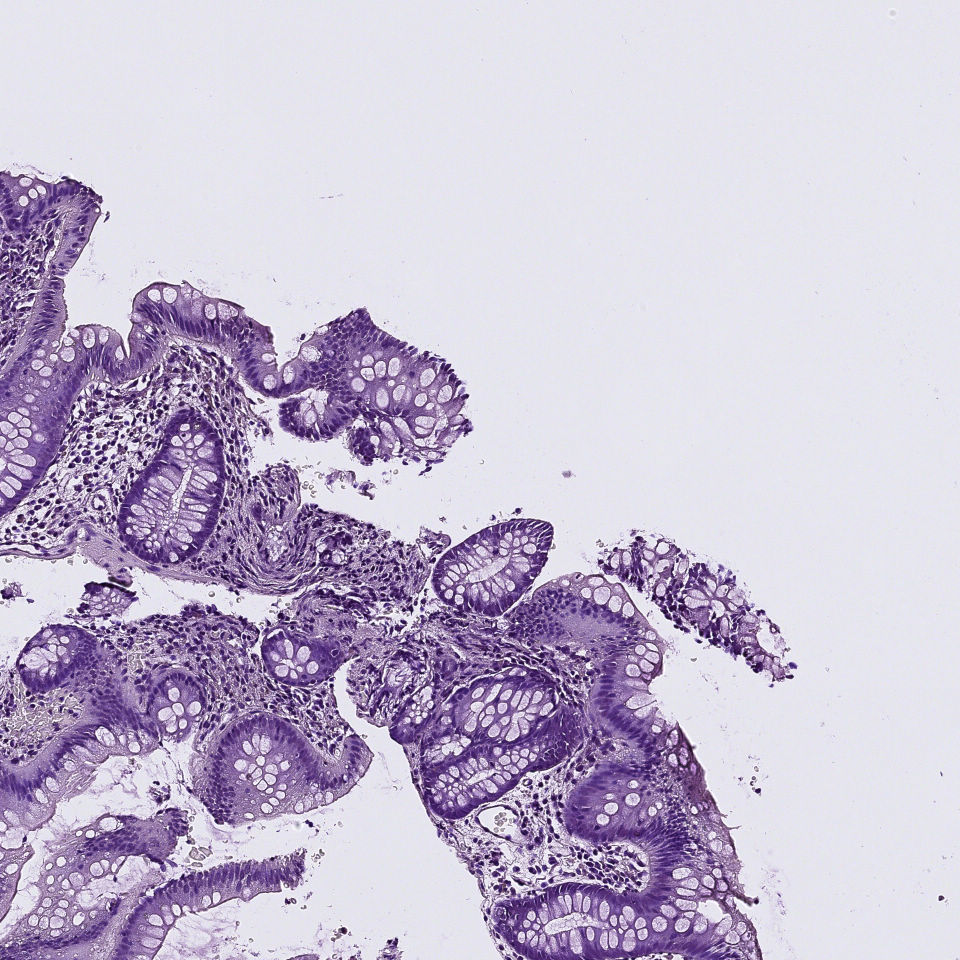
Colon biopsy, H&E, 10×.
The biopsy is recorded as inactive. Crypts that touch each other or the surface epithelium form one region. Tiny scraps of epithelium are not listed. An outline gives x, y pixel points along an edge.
Epithelium:
0,172 0,211 11,230 24,231 47,211 69,212 23,349 0,379 0,519 46,475 80,391 91,380 119,384 137,377 175,338 199,340 226,354 246,383 265,397 324,393 321,407 314,401 305,406 302,398 282,405 280,425 297,438 317,442 362,420 364,425 346,449 365,467 382,459 423,460 428,473 433,464 444,461 460,436 473,431 461,411 465,389 450,365 418,353 360,310 316,332 295,357 279,365 271,332 242,307 156,282 135,299 125,340 112,330 88,324 79,326 67,344 64,277 99,218 98,196 73,179 47,182
194,410 169,421 160,449 132,485 117,519 126,546 155,565 177,566 197,555 219,519 227,479 224,444
193,676 174,669 131,696 117,667 82,628 52,624 26,644 16,667 28,689 49,692 76,672 88,675 90,687 82,719 24,768 0,764 0,924 18,892 23,860 34,853 24,844 5,848 1,839 19,828 42,829 57,804 85,793 111,757 140,756 163,741 187,739 208,709 206,692
76,609 84,618 106,621 112,616 122,615 135,600 135,595 123,585 89,581 83,586 81,602
261,645 261,659 271,678 299,689 321,683 334,674 345,655 335,643 309,639 287,630 267,638
453,547 432,576 442,602 492,618 514,606 517,638 547,645 575,639 596,650 592,720 632,753 603,763 572,791 565,827 597,845 635,845 648,862 648,884 639,893 567,882 502,901 493,915 497,931 527,959 763,959 752,923 729,904 742,890 729,828 688,738 653,703 650,684 662,672 665,647 626,588 645,593 675,629 694,629 773,683 791,679 798,667 782,664 759,642 761,623 773,636 779,626 747,600 734,576 691,562 690,552 663,535 652,547 640,535 624,548 616,545 597,562 597,573 564,576 525,602 520,599 553,545 548,523 496,524
193,792 218,825 302,815 349,794 374,756 355,731 335,762 279,717 244,716 211,743
546,673 519,666 475,680 441,703 442,679 433,672 396,712 390,735 418,750 422,798 434,813 461,819 576,749 581,722
182,812 171,808 146,819 106,814 77,830 72,845 48,862 38,908 24,918 21,932 0,944 0,959 64,959 54,953 100,938 118,914 120,902 110,899 84,907 78,896 129,858 165,861 188,832
304,857 293,854 263,861 232,861 172,879 135,907 116,934 108,959 153,959 177,920 188,912 204,912 231,900 248,901 259,894 294,887 305,871
Epithelium makes up about 55% of the tissue, in 10 regions, 5 cut by the border.